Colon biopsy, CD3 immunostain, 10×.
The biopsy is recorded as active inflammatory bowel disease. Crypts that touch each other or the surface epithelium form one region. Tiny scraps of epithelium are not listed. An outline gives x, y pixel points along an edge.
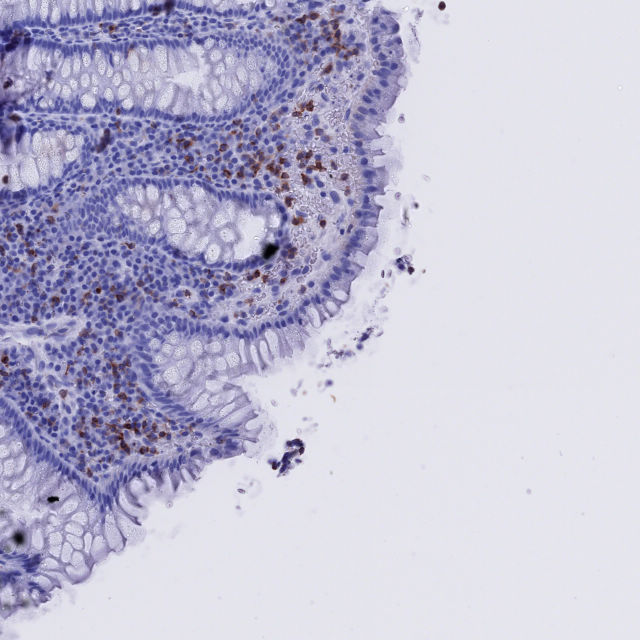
Epithelium:
(91, 134) (79, 125) (51, 120) (16, 127) (1, 124) (0, 153) (8, 164) (0, 182) (0, 202) (39, 198) (61, 186) (93, 156); excluding (25, 158) (32, 158) (35, 161) (39, 174) (39, 183) (36, 187) (24, 183) (21, 179) (20, 171) (24, 164)
(295, 64) (285, 38) (271, 32) (74, 45) (26, 38) (0, 44) (0, 113) (223, 123) (279, 93); excluding (201, 46) (205, 51) (203, 56) (205, 62) (210, 66) (210, 70) (207, 75) (207, 83) (199, 88) (200, 93) (198, 95) (195, 95) (189, 87) (183, 88) (179, 85) (175, 85) (173, 88) (174, 96) (171, 103) (166, 108) (161, 109) (157, 104) (157, 100) (161, 94) (159, 91) (153, 88) (148, 89) (142, 81) (136, 84) (134, 83) (134, 78) (128, 62) (132, 54) (135, 54) (138, 58) (138, 71) (141, 74) (146, 74) (156, 66) (154, 52) (156, 50) (164, 50) (172, 55) (168, 69) (172, 73) (178, 73) (185, 68) (194, 66) (198, 62) (198, 55) (191, 46) (193, 44)
(396, 12) (379, 5) (371, 13) (369, 42) (374, 70) (353, 101) (349, 118) (354, 149) (351, 159) (356, 166) (351, 233) (314, 290) (287, 312) (247, 328) (153, 314) (133, 334) (133, 355) (144, 385) (164, 411) (208, 435) (208, 445) (132, 460) (109, 481) (94, 484) (37, 438) (21, 414) (0, 395) (0, 490) (10, 495) (12, 503) (34, 495) (31, 507) (48, 509) (41, 519) (28, 525) (23, 519) (15, 523) (11, 511) (0, 503) (0, 558) (17, 566) (0, 571) (0, 633) (1, 621) (48, 602) (64, 582) (85, 582) (110, 554) (125, 549) (128, 539) (122, 520) (137, 525) (140, 517) (122, 505) (122, 497) (142, 511) (146, 508) (141, 502) (144, 495) (171, 501) (183, 484) (198, 481) (206, 466) (247, 450) (248, 443) (257, 442) (263, 429) (248, 428) (259, 417) (248, 394) (227, 382) (220, 391) (211, 392) (205, 386) (208, 380) (256, 373) (250, 347) (264, 340) (268, 330) (278, 337) (281, 357) (290, 356) (294, 348) (303, 349) (309, 335) (306, 326) (318, 328) (326, 313) (333, 317) (349, 301) (351, 283) (363, 269) (357, 256) (367, 257) (378, 242) (376, 228) (383, 207) (376, 198) (385, 195) (392, 162) (383, 148) (375, 149) (373, 143) (382, 138) (378, 128) (387, 123) (405, 87) (402, 81) (407, 66)
(0, 38) (14, 35) (25, 28) (79, 26) (162, 12) (186, 11) (220, 18) (246, 18) (257, 13) (286, 16) (320, 8) (330, 0) (274, 0) (272, 7) (268, 7) (265, 0) (258, 0) (246, 8) (238, 5) (235, 0) (154, 0) (152, 3) (139, 0) (140, 5) (136, 10) (132, 7) (132, 0) (126, 0) (124, 7) (121, 6) (121, 0) (103, 0) (104, 7) (100, 14) (94, 7) (81, 9) (79, 0) (67, 0) (65, 3) (63, 0) (48, 0) (48, 15) (45, 18) (37, 10) (30, 9) (28, 0) (4, 0) (0, 15)
(57, 219) (67, 233) (126, 238) (160, 247) (185, 262) (246, 272) (273, 260) (289, 241) (287, 210) (269, 193) (221, 190) (205, 180) (121, 179); excluding (230, 203) (234, 206) (236, 214) (249, 210) (254, 216) (262, 216) (266, 220) (265, 227) (267, 231) (259, 243) (259, 252) (244, 260) (234, 257) (233, 248) (241, 240) (236, 222) (231, 221) (217, 228) (213, 225) (216, 214) (224, 211)
Epithelium makes up about 45% of the tissue, in 5 regions, 4 cut by the border.